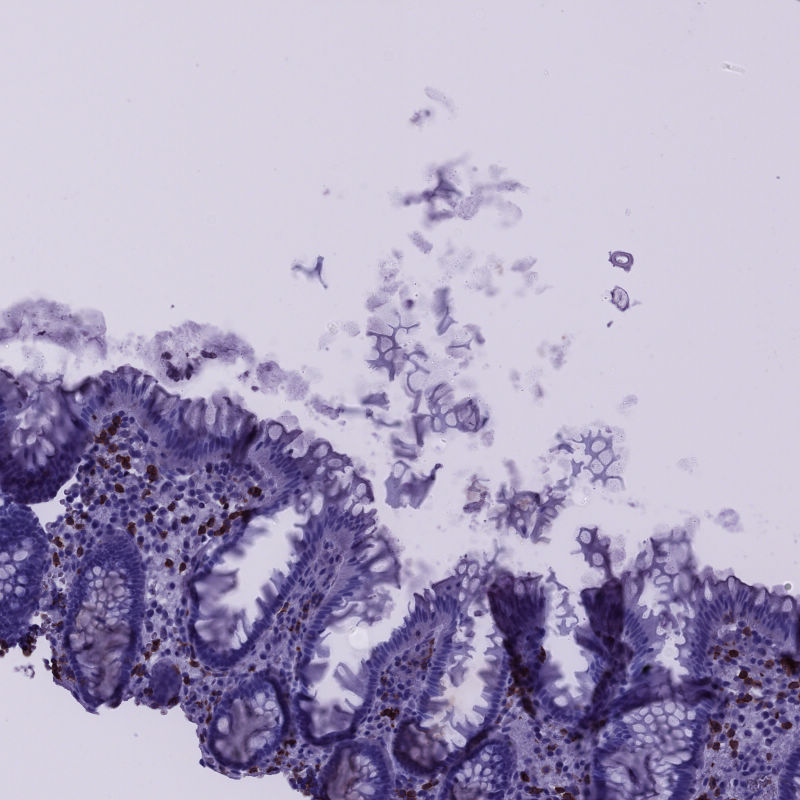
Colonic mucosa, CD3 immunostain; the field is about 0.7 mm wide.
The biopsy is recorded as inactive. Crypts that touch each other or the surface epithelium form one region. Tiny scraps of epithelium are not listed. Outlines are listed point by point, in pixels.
Epithelium makes up about 60% of the tissue, in 8 regions, 3 cut by the border.
Epithelium:
0,368 0,638 23,628 44,590 49,543 34,506 58,495 101,420 118,410 152,437 166,470 252,461 274,481 274,493 244,512 184,584 188,636 209,669 241,663 317,559 322,538 338,546 342,564 302,639 293,700 265,672 214,707 207,746 227,768 268,759 294,723 309,744 350,737 373,708 386,669 442,624 425,686 392,742 406,774 443,776 437,799 506,798 518,749 493,730 520,667 537,707 560,725 610,722 591,759 591,799 691,799 718,704 710,665 720,632 749,625 799,656 799,597 700,568 679,532 652,538 617,572 610,538 585,526 576,539 601,579 576,596 553,575 516,575 468,553 412,593 400,624 356,668 340,662 334,669 332,638 350,624 380,624 404,583 400,547 352,457 300,426 261,419 226,392 183,397 129,364 71,386; excluding 553,628 556,629 561,638 570,638 581,650 581,654 586,663 583,669 577,670 574,673 574,679 572,681 567,679 562,666 554,659 553,654 546,646; excluding 489,621 490,630 485,635 488,645 482,653 484,665 477,672 482,683 480,694 482,702 474,705 469,713 461,713 454,699 446,694 449,689 458,689 465,683 470,673 470,664 477,652 476,642 484,622; excluding 292,512 300,520 286,537 290,557 285,567 274,570 259,589 254,601 255,614 252,616 245,607 228,604 226,599 240,586 240,571 231,568 229,562 245,558 248,550 258,540 271,533 271,522 277,522 285,512
369,329 369,334 374,341 374,347 377,351 378,359 388,371 389,376 392,379 403,371 405,364 411,361 413,353 425,361 429,358 428,355 418,347 414,349 412,354 403,349 396,341 395,335 393,333 385,333 378,323 373,323
445,382 424,391 409,383 406,385 405,391 414,401 407,428 413,433 415,442 408,444 394,435 390,438 389,445 396,464 403,468 400,475 391,473 385,482 387,499 393,505 400,505 405,500 417,501 427,495 434,479 430,475 413,473 410,464 419,457 418,450 424,446 429,433 444,434 449,429 473,434 486,424 486,419 472,400 450,404 452,389
504,492 501,506 495,513 499,525 532,541 540,540 558,516 557,499 549,497 545,500 540,492 517,487
594,433 586,442 586,447 590,451 591,459 598,462 603,470 598,473 593,472 591,481 606,484 610,479 607,470 618,460 613,448 613,441 601,433
111,528 80,562 71,583 62,637 84,703 121,702 137,659 146,609 147,575 141,553 131,538
380,745 371,739 340,744 317,774 319,799 389,799 393,789 391,767
799,742 785,759 776,799 799,799